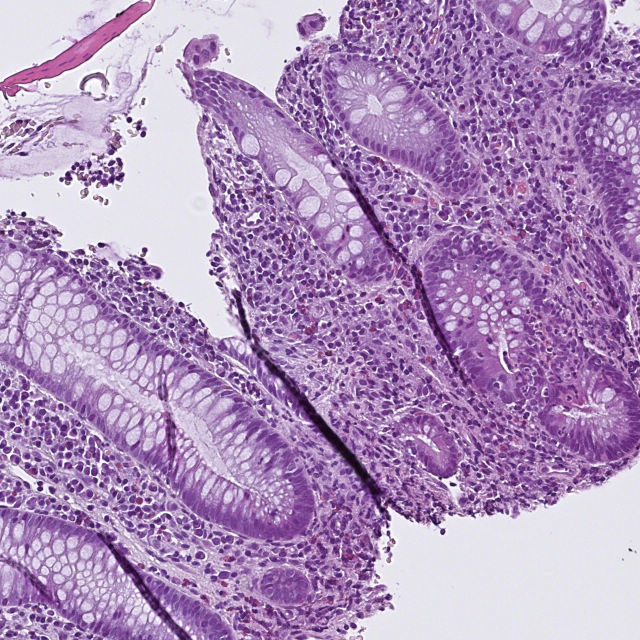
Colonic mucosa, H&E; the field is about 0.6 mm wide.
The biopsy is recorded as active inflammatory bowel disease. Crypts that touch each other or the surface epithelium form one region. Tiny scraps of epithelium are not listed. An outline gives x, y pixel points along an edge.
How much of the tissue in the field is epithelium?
About 40%.
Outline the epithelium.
190,40 176,62 189,99 228,129 239,154 259,164 348,278 365,286 381,281 393,245 349,171 257,88 209,67 219,56 216,36
325,17 318,13 307,15 298,23 298,32 302,37 308,38 313,33 320,31 324,27 326,22
328,60 322,75 324,94 358,144 412,170 447,197 467,197 481,188 481,171 463,151 447,116 396,66 353,51
474,0 508,37 574,64 595,53 605,29 604,0
603,82 579,97 572,136 611,240 639,264 639,88
0,235 1,363 62,400 205,519 262,541 285,541 306,528 316,502 304,470 239,393 134,323 61,259; excluding 173,406 193,414 205,424 221,460 230,465 230,479 211,467 199,453 193,441 179,429 174,420; excluding 61,342 66,339 71,339 83,350 94,353 104,363 106,369 117,373 127,374 131,383 138,388 142,395 156,398 162,403 163,407 161,409 149,409 106,383 101,382 96,375 88,374 75,356 63,350
435,241 424,256 421,303 441,345 460,354 472,385 529,411 554,443 589,462 632,452 639,444 633,386 581,344 525,261 464,231
215,343 217,351 244,366 260,386 290,412 312,423 320,419 319,411 306,392 281,368 272,355 235,336 224,337
0,506 0,605 48,605 107,639 235,639 218,614 143,572 110,536
392,427 394,442 409,450 428,472 442,479 456,472 461,458 452,434 435,416 416,411
259,582 259,590 263,596 282,606 303,602 311,587 302,573 288,567 266,572